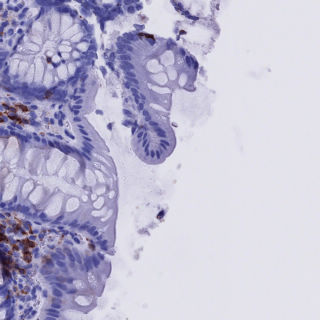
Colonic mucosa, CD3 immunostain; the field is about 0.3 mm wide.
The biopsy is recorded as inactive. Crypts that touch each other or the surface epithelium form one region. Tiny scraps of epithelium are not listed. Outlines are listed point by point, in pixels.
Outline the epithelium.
140,0 33,0 25,22 0,50 0,91 67,104 75,140 68,144 0,125 0,209 82,233 95,246 61,246 45,254 39,319 87,315 112,274 119,178 106,141 89,120 101,86 90,19 114,23 133,15; excluding 54,149 58,149 66,157 72,157 79,163 75,176 82,179 82,189 88,197 86,202 78,196 63,193 57,188 50,191 33,178 37,174 41,161 48,160
136,29 116,43 122,125 131,132 131,146 138,159 153,165 165,161 177,144 171,120 173,96 178,90 191,92 195,88 199,64 172,40
0,253 0,319 16,319 15,301 8,283 9,268
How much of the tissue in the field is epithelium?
About 60%.